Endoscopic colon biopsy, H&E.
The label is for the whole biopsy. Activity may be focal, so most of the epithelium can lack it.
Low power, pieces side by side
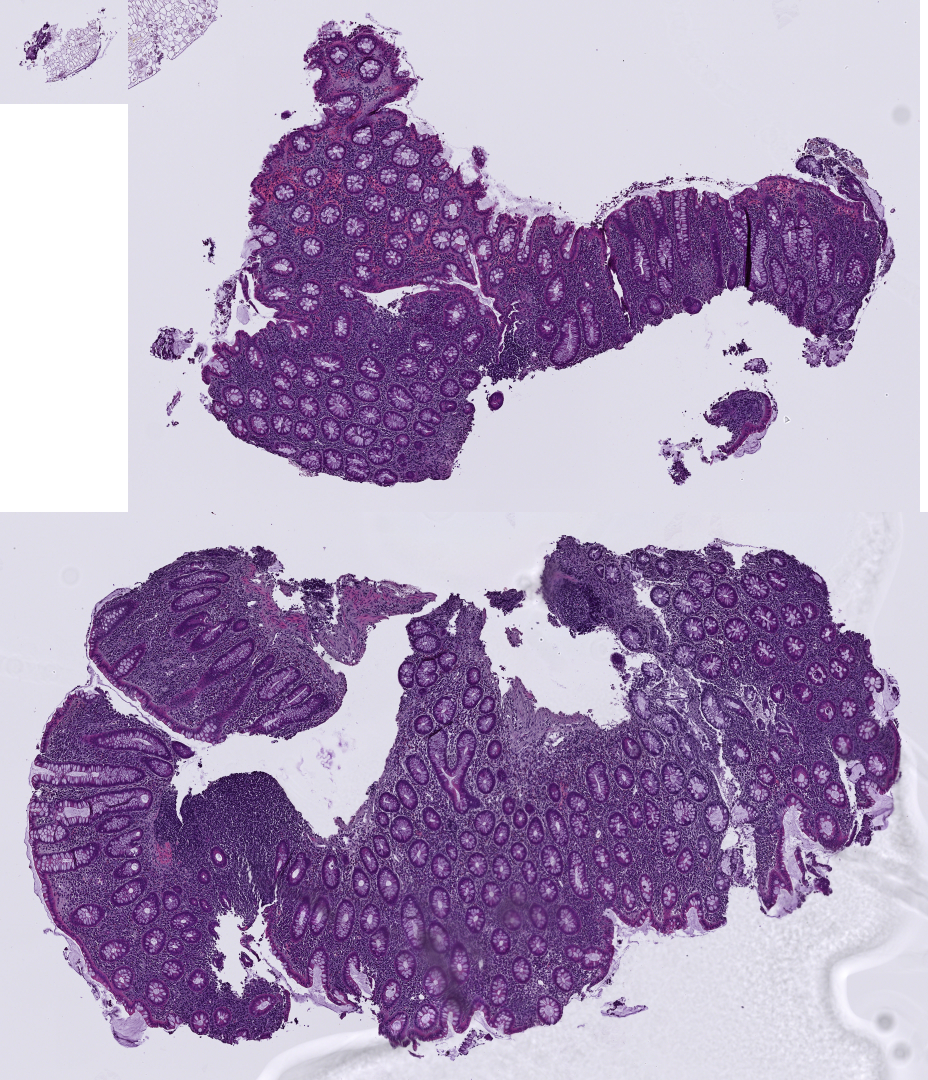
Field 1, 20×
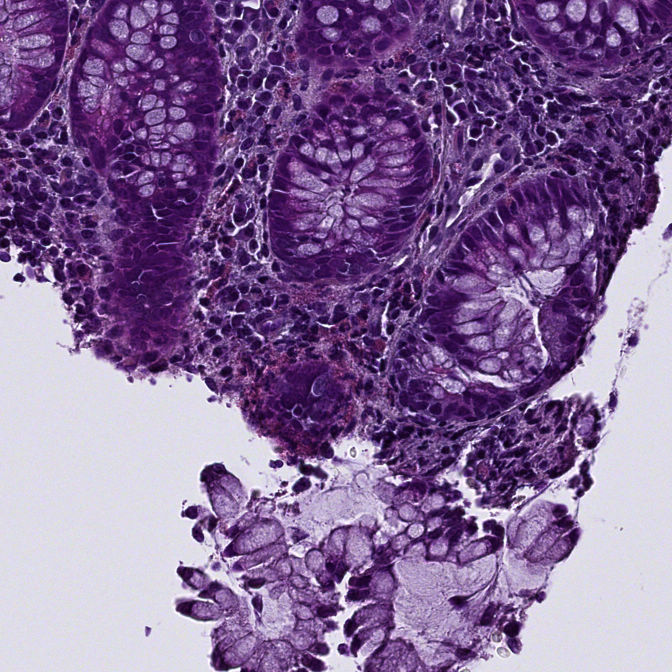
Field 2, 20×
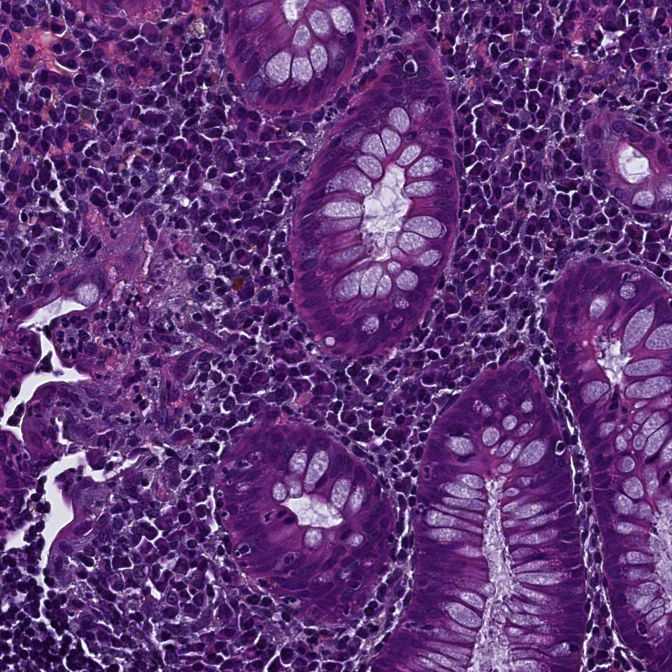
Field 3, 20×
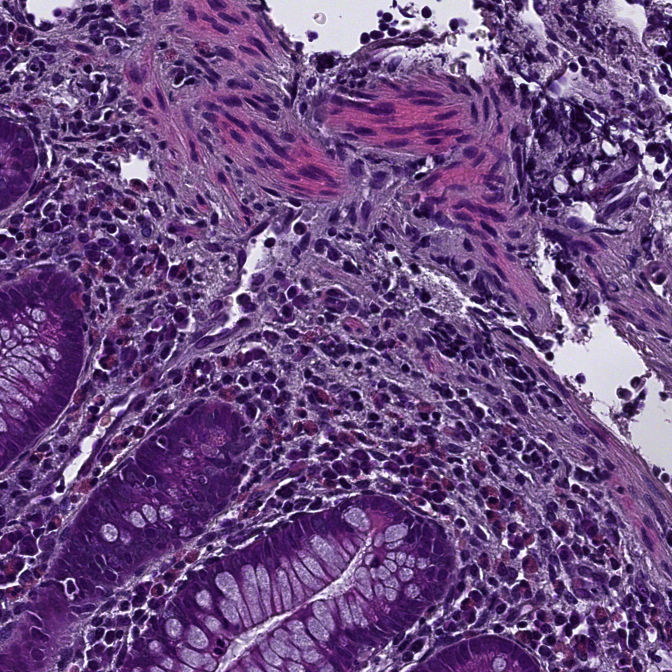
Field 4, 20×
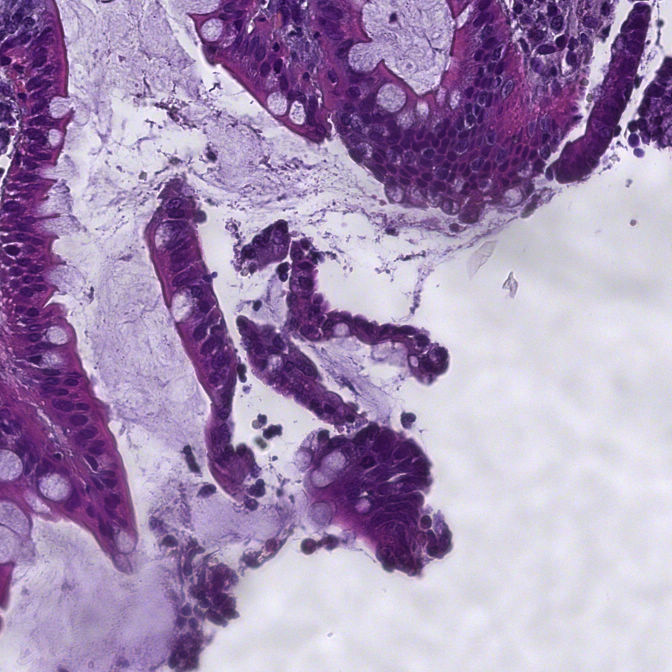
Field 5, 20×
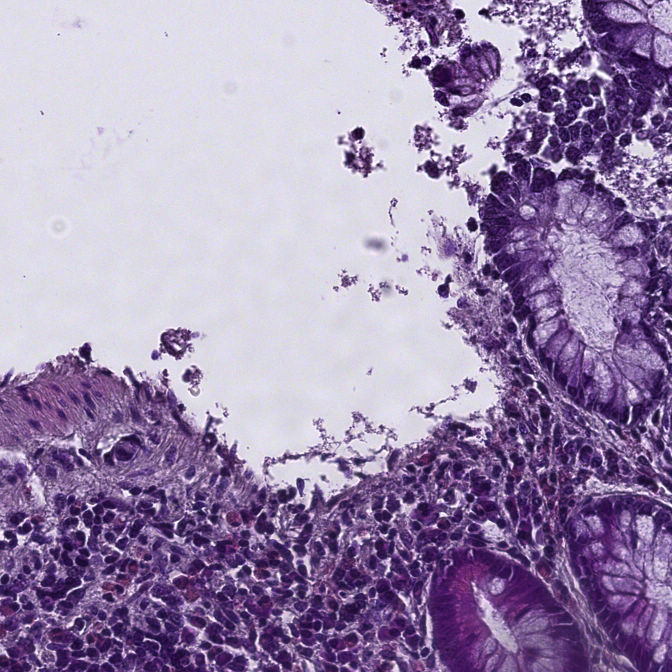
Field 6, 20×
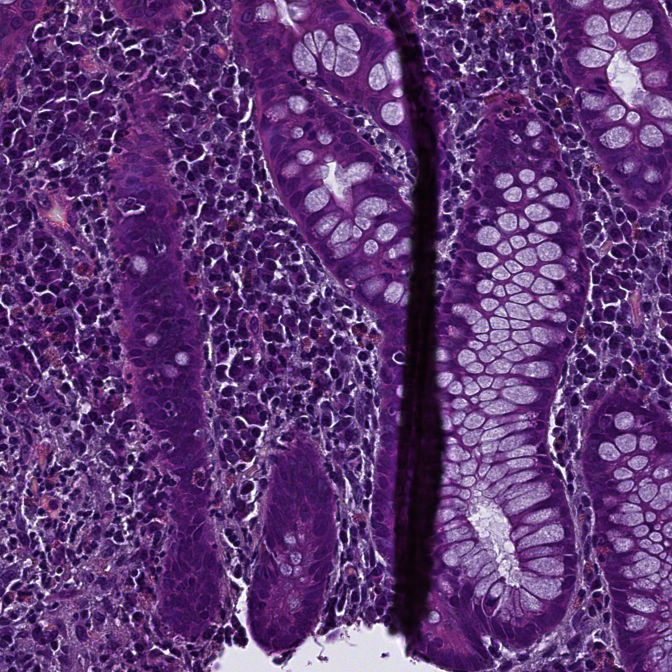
Inflammatory bowel disease, active.